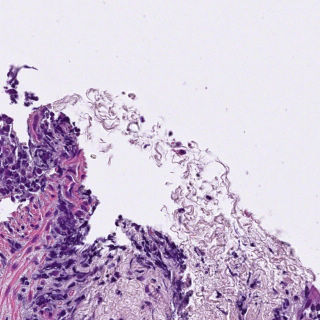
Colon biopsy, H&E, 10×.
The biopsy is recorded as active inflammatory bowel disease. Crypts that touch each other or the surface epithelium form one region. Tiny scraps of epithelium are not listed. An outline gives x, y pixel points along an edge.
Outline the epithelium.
There is no epithelium in this field.